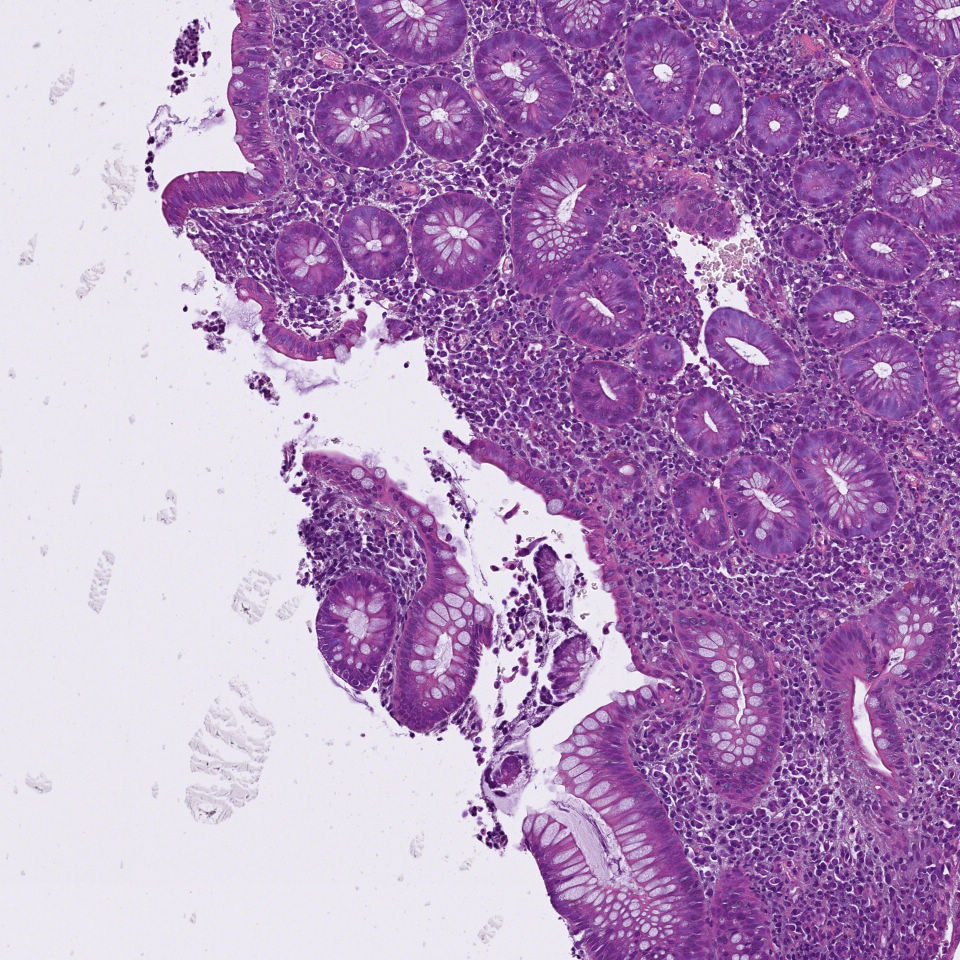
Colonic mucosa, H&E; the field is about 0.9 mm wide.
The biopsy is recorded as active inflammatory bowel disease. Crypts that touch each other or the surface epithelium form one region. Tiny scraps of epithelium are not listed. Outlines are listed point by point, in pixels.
Epithelium makes up about 45% of the tissue, in 36 regions, 11 cut by the border.
Epithelium:
266,0 233,0 239,22 232,33 227,99 237,144 253,167 245,172 191,172 174,179 162,195 162,213 172,226 182,225 193,210 255,202 273,196 282,186 284,166 267,123 270,74 278,64
486,126 473,97 443,77 411,83 400,100 401,114 380,90 348,83 328,93 315,115 323,145 351,165 374,169 402,154 406,128 427,154 451,161 468,156 481,143
357,0 369,36 405,61 430,65 450,58 466,38 468,18 461,0
495,34 474,57 478,87 509,125 541,135 569,111 570,79 540,39 519,31
536,0 543,19 561,40 586,49 610,38 621,24 626,0
636,24 629,34 624,68 637,102 650,117 668,126 690,126 710,143 730,138 745,118 750,143 772,156 787,152 799,140 803,124 788,99 767,94 745,114 733,74 713,66 701,76 699,55 687,37 657,17
677,0 690,14 701,20 719,17 726,9 736,29 750,35 773,25 794,1
851,77 827,85 815,101 815,120 832,135 841,137 872,125 876,116 868,90
817,0 821,7 830,15 854,26 862,26 876,19 891,1
877,50 867,70 883,102 904,117 913,119 926,114 934,106 940,89 934,66 905,46
896,0 893,20 900,36 941,59 959,54 959,14 950,18 938,16 941,10 959,7 959,0
958,65 949,75 945,82 943,96 939,105 939,116 946,124 959,133 959,65
506,235 488,203 455,192 440,195 421,209 410,237 390,213 367,205 343,220 337,246 319,227 295,223 279,239 276,262 296,291 322,297 345,278 344,260 357,274 380,280 398,272 412,248 421,273 432,284 463,290 480,283 497,266
580,142 540,155 512,204 511,254 520,285 552,297 561,331 611,349 636,338 645,318 627,264 597,253 627,163 612,147
649,173 649,205 667,215 682,231 717,240 736,232 738,227 730,207 702,179 671,170 655,169
786,232 784,246 791,256 802,261 809,261 821,254 824,247 822,238 809,227 793,226
849,164 830,160 807,162 797,170 793,178 796,194 816,208 842,199 852,189 856,179 856,173
958,155 925,146 878,171 872,194 877,204 904,224 879,212 866,212 851,222 842,244 861,273 894,284 916,278 930,255 911,227 939,235 959,230
235,285 238,299 244,302 253,299 261,306 259,313 264,323 262,332 267,339 267,346 290,358 305,361 333,359 341,364 350,358 352,347 360,348 366,340 363,334 366,331 364,324 367,315 363,308 357,309 357,317 348,320 333,336 325,340 312,340 285,328 279,322 276,302 261,284 252,278 242,278
386,320 388,335 395,342 401,340 408,332 412,331 414,328 412,324 403,320 389,318
585,364 571,383 573,400 583,418 601,427 611,427 638,413 643,397 629,370 606,361
649,338 638,348 639,367 654,379 672,378 680,371 685,360 682,346 670,336
711,315 704,342 730,376 765,394 779,394 795,384 801,374 795,355 768,323 731,307; excluding 727,339 737,339 754,347 768,360 768,362 766,364 756,364 750,362 748,357 745,355 741,355 738,352 737,348 731,345 727,341
811,300 809,329 828,347 850,349 842,357 840,374 865,410 904,420 920,409 928,394 942,421 959,435 959,278 932,282 919,297 925,314 944,327 926,348 925,371 904,339 881,332 880,308 862,292 837,285
309,452 302,461 305,469 368,506 379,503 398,511 423,539 427,580 402,635 391,709 400,724 429,731 470,695 483,650 494,639 494,613 475,597 457,559 458,544 428,505 405,493 381,467 336,451
447,430 443,439 459,453 495,466 539,495 550,514 580,524 589,557 614,601 616,628 636,670 653,679 618,693 579,723 562,744 557,766 566,790 610,829 628,880 618,886 602,880 567,827 546,812 534,812 523,822 522,841 537,861 550,902 590,959 708,959 715,953 718,959 773,959 768,924 747,876 739,868 724,872 708,911 699,877 665,808 633,766 633,725 648,712 681,709 692,697 679,676 645,660 636,636 634,600 599,516 524,459 488,440 465,443
603,461 602,470 616,485 634,490 645,483 647,474 637,459 625,454 613,454
895,486 884,462 869,447 838,430 811,432 795,446 791,457 795,484 773,461 746,457 726,468 723,498 705,478 689,474 675,484 673,501 700,546 718,547 729,537 731,522 756,553 776,558 794,555 811,538 807,500 830,532 847,539 870,538 892,523 898,503
703,388 680,406 676,429 689,448 716,458 739,444 742,427 726,399 712,388
354,571 329,591 316,617 319,649 332,670 362,691 374,681 396,631 398,605 383,579
544,544 534,556 534,567 546,605 551,612 557,613 565,604 565,587 558,574 560,557 552,546
584,633 567,638 555,650 548,677 554,694 560,699 571,699 583,682 582,673 595,651
690,611 677,619 677,633 705,688 696,752 716,792 746,805 778,760 781,692 769,659 747,633 719,615
924,579 843,625 818,663 817,704 841,793 886,860 909,847 901,808 915,780 894,697 943,667 954,628 949,597; excluding 857,681 860,681 866,689 863,706 868,715 871,729 871,739 875,748 874,755 872,755 865,747 855,726 855,721 858,718 855,713 855,693
528,757 510,752 497,770 494,771 488,767 483,772 485,782 493,789 499,789 512,784 521,773 522,766 528,762
959,897 952,919 953,929 950,945 943,955 940,955 937,959 953,959 954,953 959,945